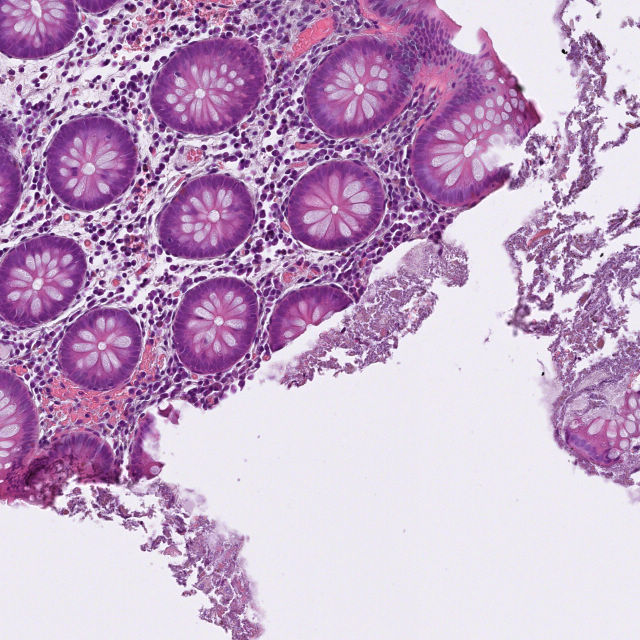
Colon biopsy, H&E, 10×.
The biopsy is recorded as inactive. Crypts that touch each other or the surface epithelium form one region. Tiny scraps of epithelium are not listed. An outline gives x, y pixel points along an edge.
Epithelium makes up about 40% of the tissue, in 14 regions, 6 cut by the border.
Epithelium:
0,121 1,226 12,216 18,206 23,188 20,170 13,156 13,147 16,141 14,129 7,123
0,51 32,61 53,55 79,28 77,4 96,13 123,0 0,0
102,115 86,115 64,126 47,151 52,189 79,211 95,211 117,201 138,164 128,131
258,49 229,38 182,48 158,75 150,95 154,111 185,134 210,136 236,125 258,103 267,79
363,0 388,31 349,40 321,63 305,89 310,115 330,135 359,137 387,124 416,88 445,85 414,142 412,174 435,202 472,207 512,173 511,163 489,166 482,155 494,138 520,145 537,110 482,28 472,54 452,44 460,29 435,0
75,241 49,234 27,240 8,254 0,266 0,312 6,320 31,329 69,307 88,266
240,181 206,175 187,184 162,211 158,221 162,246 177,257 196,261 238,247 256,216 251,194
371,170 351,161 332,161 308,173 288,201 294,236 321,251 340,251 368,237 386,206 383,187
0,369 0,500 47,505 70,478 108,484 118,478 109,445 79,431 65,434 29,464 40,431 37,409 26,385
123,309 98,308 69,328 59,348 59,365 71,382 100,393 127,381 140,358 143,340 137,322
239,279 210,279 191,290 179,307 173,345 195,373 226,370 249,350 260,316 256,295
348,297 335,286 309,286 291,292 280,302 269,322 271,348 281,350 303,334 308,326 318,326 335,313 345,311 350,305
152,416 144,419 136,430 130,453 128,472 135,482 151,480 161,472 160,461 146,449 147,442 152,443 154,450 159,449 161,435 156,428 155,418
639,389 628,391 609,416 569,417 562,426 562,442 597,466 611,467 639,437